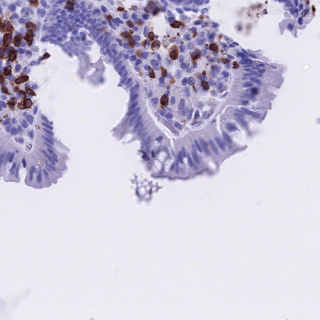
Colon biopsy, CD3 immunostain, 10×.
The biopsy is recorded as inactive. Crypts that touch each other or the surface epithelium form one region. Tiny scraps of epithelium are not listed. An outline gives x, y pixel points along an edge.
Epithelium:
45,113 38,117 34,147 30,151 23,150 0,132 0,179 18,183 20,170 23,169 24,184 42,189 55,184 63,176 69,151 55,135 54,123
43,0 47,9 44,38 69,57 77,58 79,78 92,86 102,85 107,65 118,75 117,84 128,94 128,100 112,132 119,140 130,134 129,141 139,142 140,160 155,179 187,181 215,174 226,159 245,149 245,144 234,140 241,130 248,139 256,135 257,129 250,124 264,121 284,83 283,66 260,49 240,47 235,51 230,94 218,120 184,136 169,138 150,115 142,85 98,9 86,0
271,0 279,3 283,11 284,17 278,25 279,33 281,35 285,31 288,31 294,37 297,36 297,11 294,0
Epithelium makes up about 45% of the tissue, in 3 regions, 3 cut by the border.